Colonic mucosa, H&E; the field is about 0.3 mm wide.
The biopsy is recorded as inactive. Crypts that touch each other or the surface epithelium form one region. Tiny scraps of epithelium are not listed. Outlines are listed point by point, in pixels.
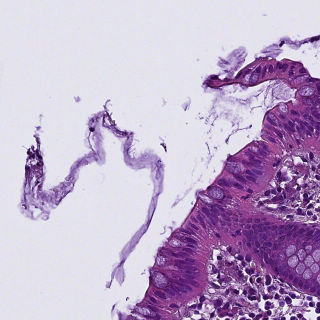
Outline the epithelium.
(302, 63) (260, 57) (234, 77) (211, 74) (205, 80) (207, 88) (218, 91) (281, 80) (296, 90) (296, 102) (269, 110) (258, 136) (230, 155) (221, 173) (197, 194) (185, 221) (156, 254) (144, 297) (123, 319) (183, 319) (181, 309) (205, 292) (214, 251) (222, 246) (245, 251) (272, 274) (319, 298) (319, 227) (279, 219) (248, 204) (289, 156) (314, 152) (319, 157) (319, 78)
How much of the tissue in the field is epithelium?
About 45%.